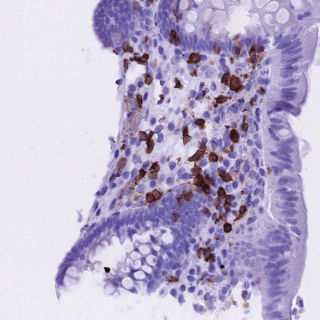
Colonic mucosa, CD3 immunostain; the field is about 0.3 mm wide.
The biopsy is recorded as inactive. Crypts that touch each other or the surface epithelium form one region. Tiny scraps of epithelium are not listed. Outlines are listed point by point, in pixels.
Epithelium makes up about 45% of the tissue, in 3 regions, 2 cut by the border.
Epithelium:
(101, 0) (92, 17) (95, 35) (106, 48) (113, 49) (128, 44) (137, 25) (139, 6) (134, 0)
(161, 0) (158, 26) (175, 46) (237, 58) (271, 51) (273, 85) (260, 124) (272, 217) (261, 232) (230, 249) (229, 262) (254, 276) (265, 319) (292, 319) (305, 269) (308, 209) (299, 138) (289, 117) (301, 114) (309, 95) (319, 0); excluding (248, 2) (250, 4) (250, 7) (248, 9) (248, 16) (252, 18) (256, 14) (257, 22) (255, 24) (246, 25) (244, 27) (243, 33) (237, 32) (232, 34) (226, 29) (226, 25) (230, 20) (230, 15) (236, 7) (242, 4) (246, 4)
(212, 199) (204, 192) (183, 186) (149, 207) (108, 217) (85, 233) (66, 255) (55, 278) (56, 290) (60, 292) (77, 284) (81, 274) (94, 269) (98, 263) (97, 254) (112, 245) (116, 238) (122, 245) (128, 240) (132, 248) (110, 270) (107, 277) (110, 290) (154, 293) (181, 269) (193, 240) (210, 214)